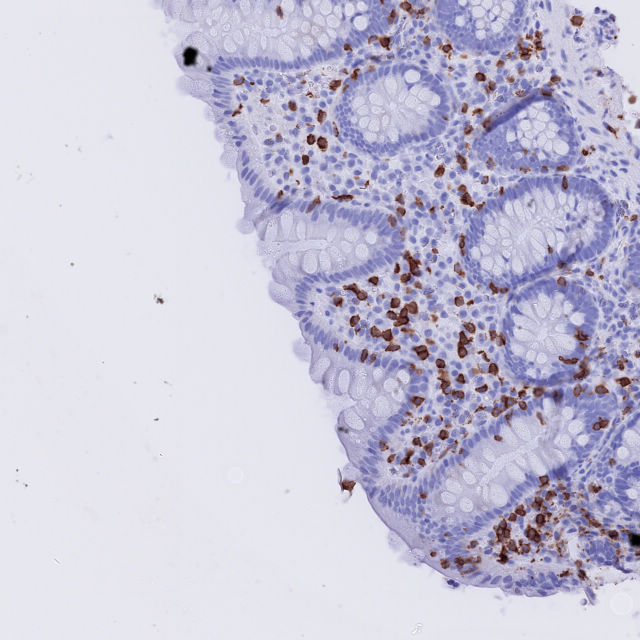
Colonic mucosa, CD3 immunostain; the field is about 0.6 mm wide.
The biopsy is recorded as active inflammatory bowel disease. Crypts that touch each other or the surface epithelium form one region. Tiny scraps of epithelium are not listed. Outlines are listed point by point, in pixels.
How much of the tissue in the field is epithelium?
About 55%.
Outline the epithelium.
153,0 190,29 176,58 185,90 206,105 214,138 222,144 219,159 240,176 241,226 255,232 258,248 271,254 267,291 297,321 302,343 294,352 308,364 315,384 346,403 335,424 347,459 341,484 348,491 359,485 391,535 417,563 468,587 498,588 506,597 585,590 585,577 568,569 498,566 478,541 532,492 578,469 618,410 615,394 605,388 565,386 594,341 600,309 588,289 554,274 609,249 617,206 599,182 567,174 581,139 562,98 540,88 483,123 472,145 477,160 490,170 527,176 472,210 458,245 463,271 476,286 495,295 513,293 498,337 506,377 541,390 465,436 458,449 421,475 397,479 388,472 390,456 429,396 431,380 410,360 344,338 320,313 319,296 328,287 397,268 407,231 383,210 306,199 279,188 261,163 236,100 241,73 311,71 384,37 401,17 396,1
434,72 397,62 353,73 341,84 334,108 341,138 361,155 395,158 443,135 452,118 451,96
433,17 438,29 460,52 493,55 510,49 522,38 530,1 434,0
638,241 629,249 624,264 623,274 629,286 639,293 639,241
637,412 615,433 604,454 610,466 615,470 615,479 612,488 603,491 598,496 595,507 600,512 620,513 639,522 639,412